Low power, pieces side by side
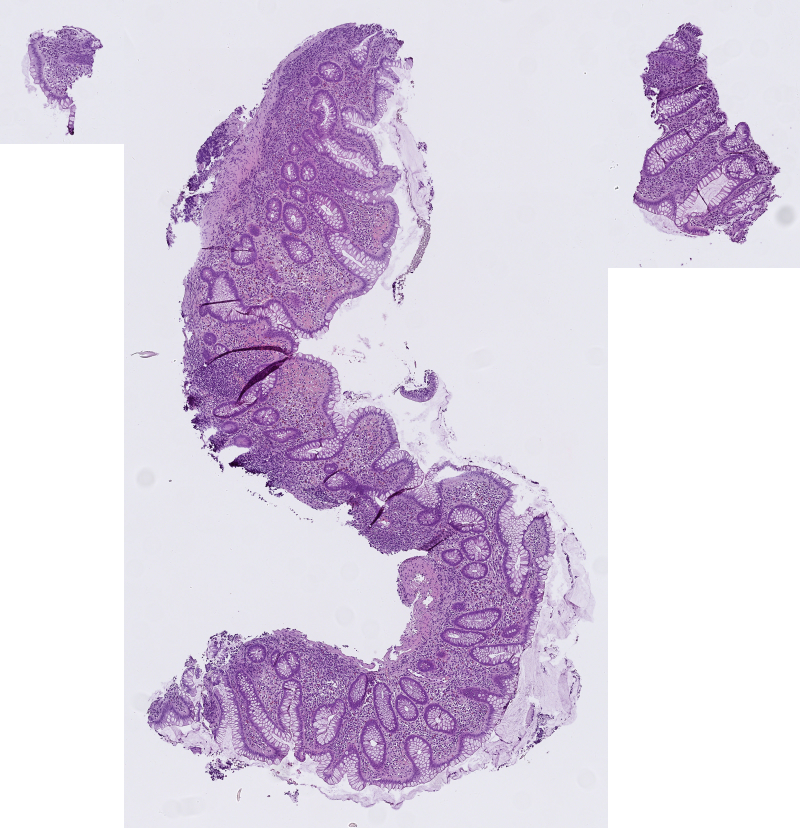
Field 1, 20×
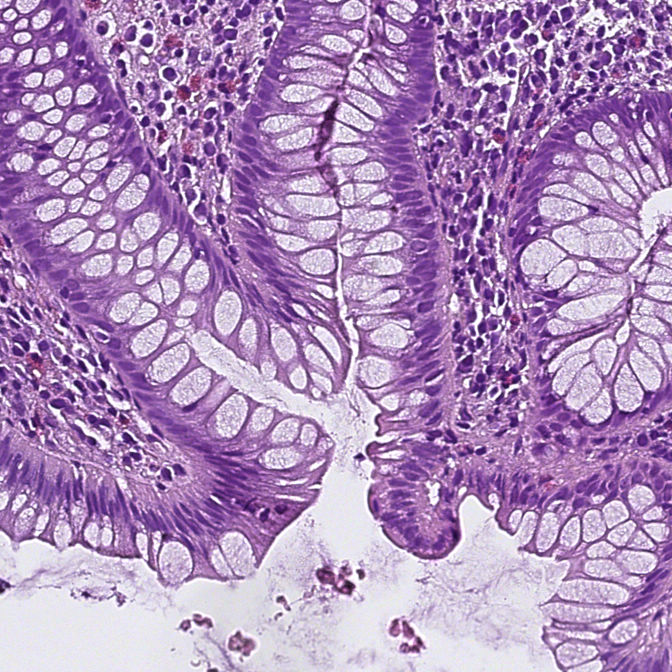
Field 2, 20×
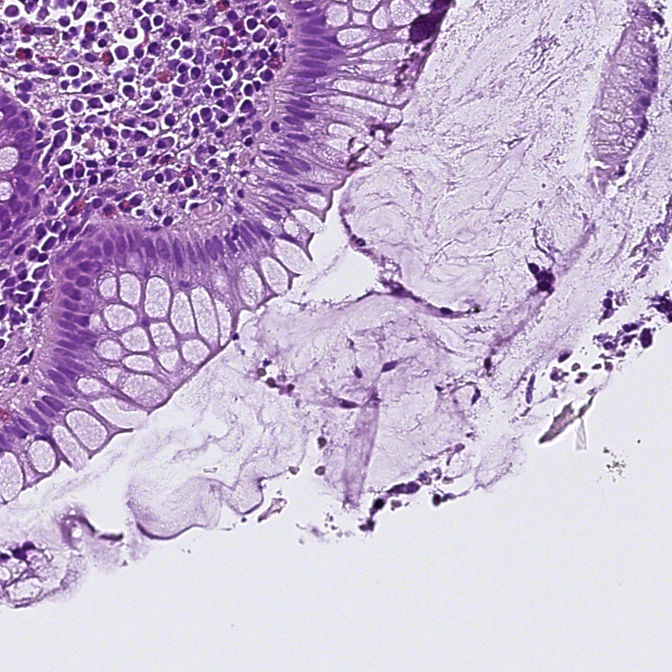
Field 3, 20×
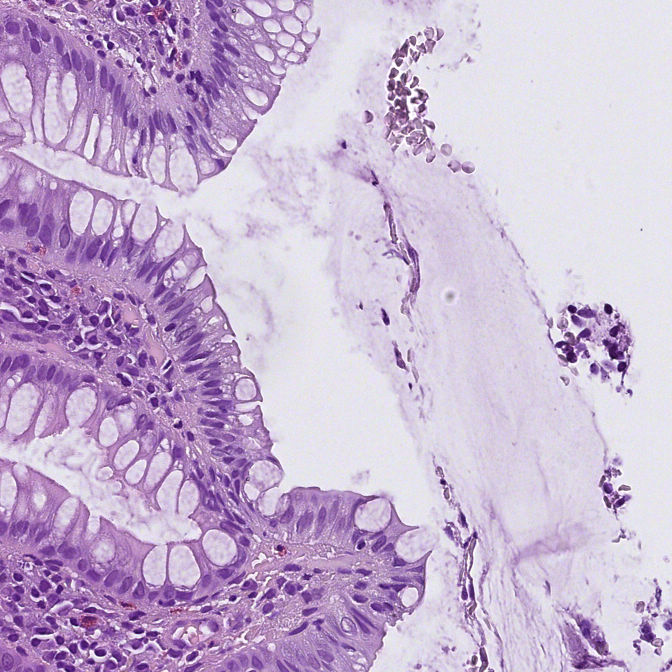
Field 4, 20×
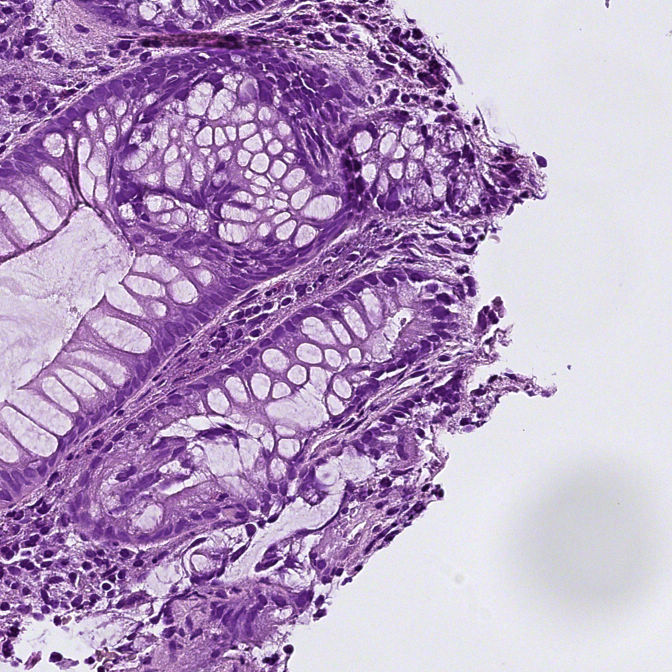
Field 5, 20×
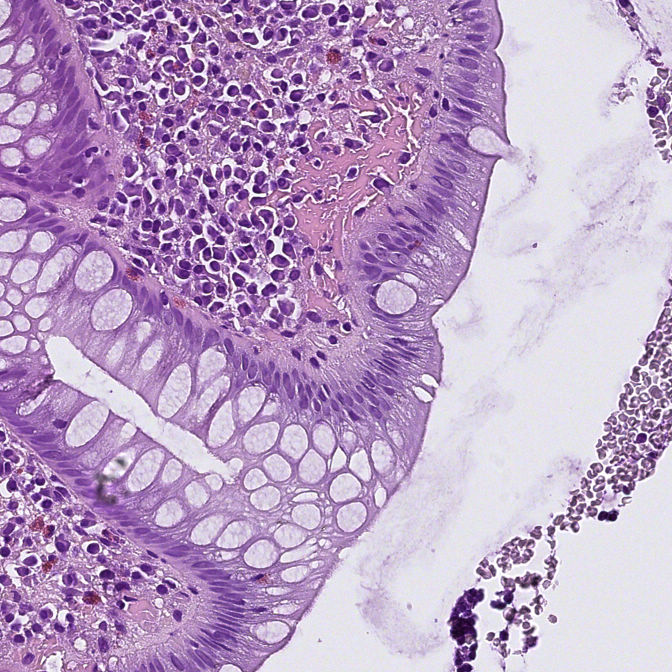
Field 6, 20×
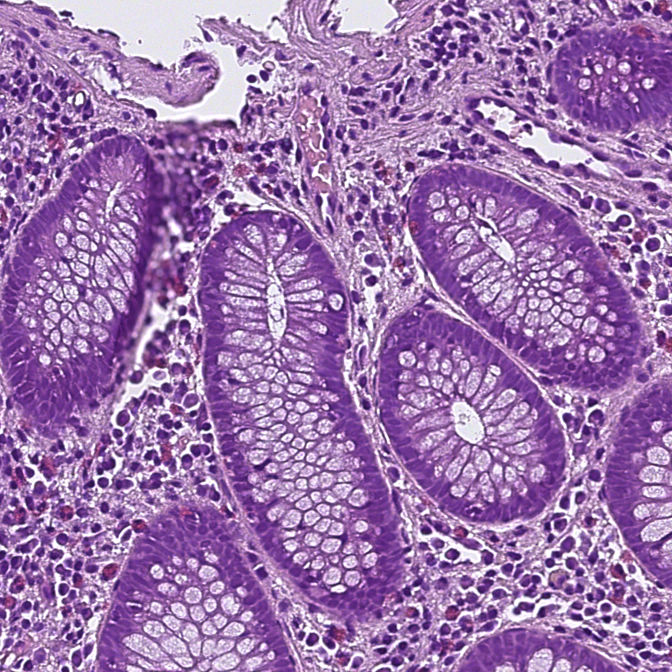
Endoscopic colon biopsy, H&E.
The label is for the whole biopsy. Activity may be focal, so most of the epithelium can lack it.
Colonic mucosa without active inflammation.